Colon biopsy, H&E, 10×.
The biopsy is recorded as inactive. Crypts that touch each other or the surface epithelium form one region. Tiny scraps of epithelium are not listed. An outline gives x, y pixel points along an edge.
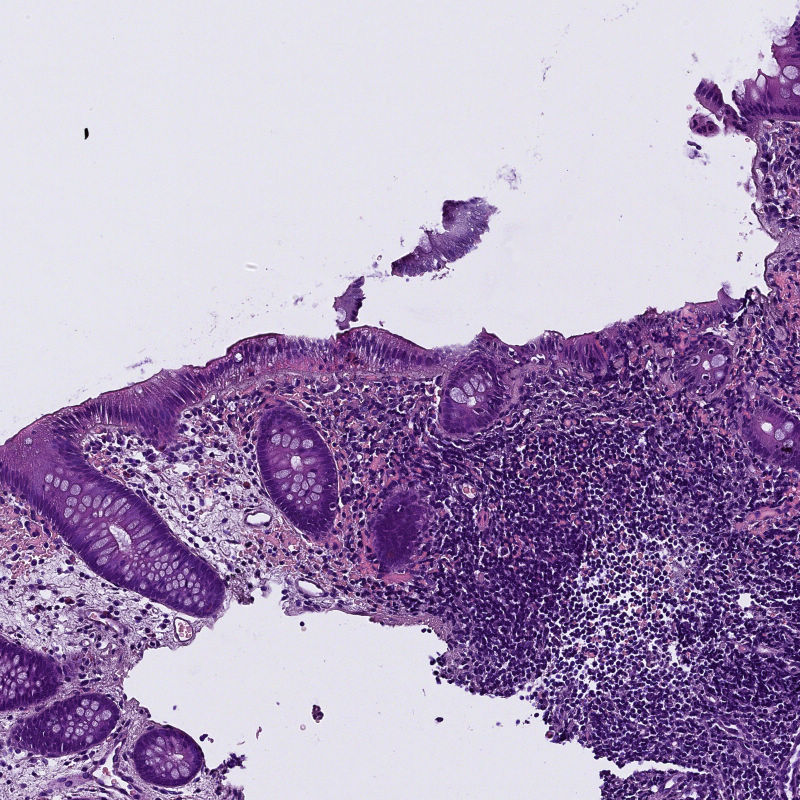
Epithelium:
691,120 690,127 695,133 707,137 715,134 718,131 718,127 711,120 708,120 703,115 695,115
799,15 772,45 773,74 759,69 731,92 730,103 709,79 697,85 697,101 726,128 749,136 767,120 799,121
494,207 480,197 447,199 441,208 443,230 427,230 424,239 413,251 392,263 392,273 397,276 421,276 441,271 463,258 489,230
634,338 626,324 584,335 541,336 525,345 508,344 484,330 466,345 424,348 376,327 350,327 364,299 364,280 359,278 334,304 342,317 335,336 249,337 203,366 163,370 46,415 0,444 0,491 30,506 100,577 202,619 222,608 223,581 143,498 91,465 84,440 93,431 126,428 166,443 183,413 216,392 284,372 325,373 357,365 380,373 444,376 440,425 448,434 463,436 498,418 513,388 509,373 536,360 596,374 613,366
722,291 715,300 693,304 688,309 685,320 695,334 685,342 674,358 674,371 679,382 688,392 698,396 711,394 724,387 733,369 734,354 731,347 712,333 701,333 704,329 729,321 739,310 741,302
272,408 262,417 256,438 262,481 293,525 315,541 324,540 338,511 332,453 301,413 289,406
414,494 398,494 375,517 370,558 385,573 404,566 416,552 425,511
753,391 741,418 744,440 757,455 799,472 799,419 761,392
0,635 0,714 54,696 64,676 58,661
121,714 107,696 78,692 20,721 11,731 11,739 27,752 57,758 100,745
151,728 133,749 138,775 145,782 168,789 188,785 204,765 202,749 188,734 172,726
Epithelium makes up about 25% of the tissue, in 11 regions, 4 cut by the border.